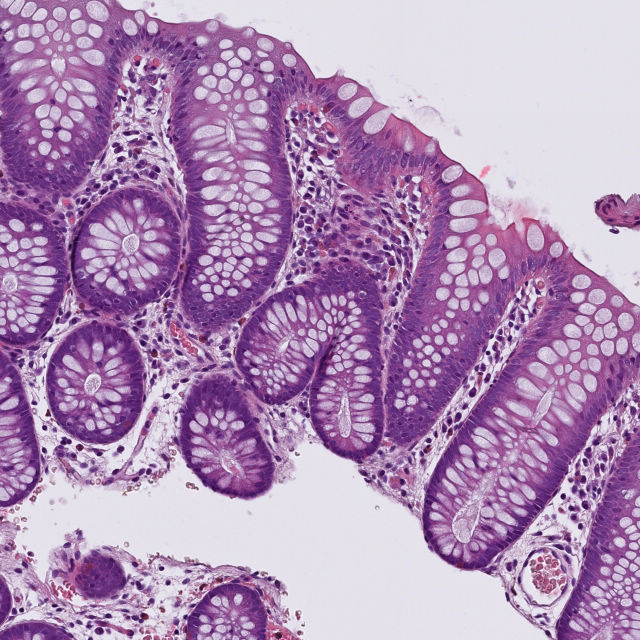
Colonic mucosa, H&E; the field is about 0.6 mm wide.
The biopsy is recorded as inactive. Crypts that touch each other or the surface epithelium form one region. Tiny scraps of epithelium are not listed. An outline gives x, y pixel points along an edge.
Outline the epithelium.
0,0 0,153 8,175 35,191 66,197 85,181 108,144 130,59 164,66 189,216 180,304 205,337 247,312 288,254 295,213 285,156 289,107 308,103 325,116 342,147 338,170 356,190 373,194 401,176 419,179 429,232 385,384 383,300 372,274 348,259 270,297 236,348 246,387 265,404 284,404 313,381 311,424 339,457 362,462 385,435 401,447 424,437 515,294 541,282 540,315 446,449 422,511 429,547 452,566 477,571 509,550 559,491 592,430 639,384 639,307 547,224 495,223 483,184 412,123 389,113 370,130 386,105 353,79 316,76 289,44 217,19 166,22 116,0
170,205 144,187 123,188 78,224 68,256 63,237 45,216 20,202 2,202 0,341 22,347 46,334 65,296 70,269 79,298 101,313 128,317 157,300 181,259 182,227
0,351 0,509 23,501 41,478 42,456 22,377
93,322 74,330 53,354 46,395 55,420 68,434 89,444 110,444 137,423 146,375 142,355 127,331
214,375 193,387 181,410 181,454 209,489 251,500 271,488 276,467 245,393 232,379
639,429 618,458 592,517 584,563 557,622 557,639 639,639
0,635 0,639 71,639 55,625 39,620 21,622
0,576 0,627 10,613 13,603 9,587
95,552 83,560 77,570 75,584 85,597 99,601 116,595 125,586 126,578 119,562
258,592 237,581 212,588 188,618 185,639 269,639 268,615
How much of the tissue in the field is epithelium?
About 65%.